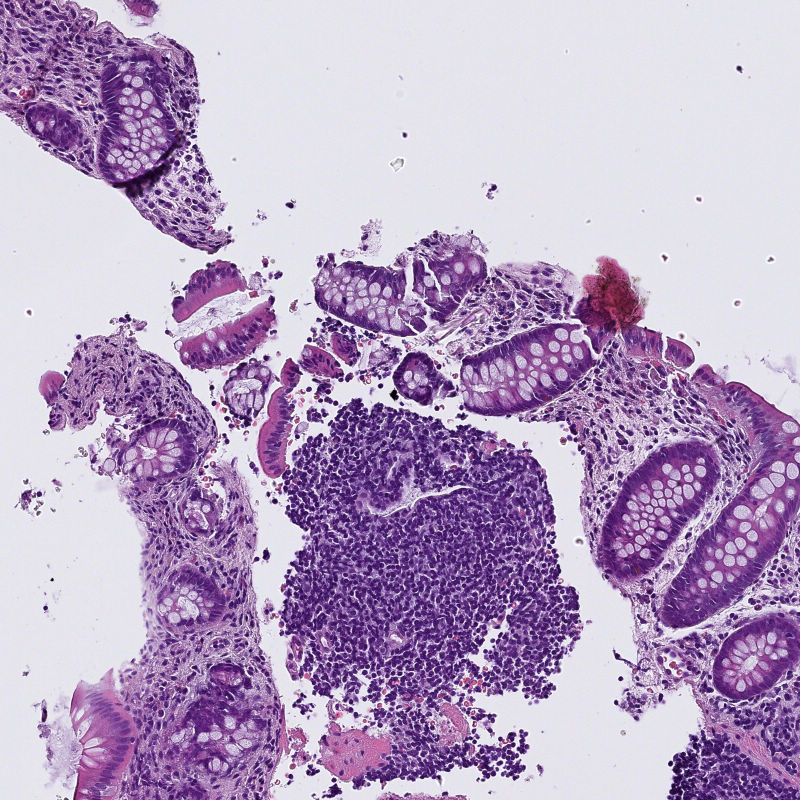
Colon biopsy, H&E, 10×.
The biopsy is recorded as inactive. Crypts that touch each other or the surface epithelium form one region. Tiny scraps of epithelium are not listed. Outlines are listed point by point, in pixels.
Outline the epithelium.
(26, 110) (25, 123) (30, 132) (41, 140) (59, 148) (69, 149) (81, 136) (82, 130) (78, 121) (53, 104) (38, 104)
(149, 50) (117, 56) (100, 78) (106, 121) (97, 168) (117, 189) (154, 177) (182, 138) (167, 105) (170, 78)
(117, 0) (135, 15) (150, 18) (159, 10) (159, 5) (154, 0)
(488, 267) (481, 255) (468, 245) (457, 246) (448, 256) (425, 260) (435, 280) (430, 278) (423, 261) (416, 261) (412, 266) (412, 291) (418, 298) (409, 302) (405, 295) (405, 270) (352, 261) (337, 265) (334, 255) (329, 253) (314, 281) (314, 298) (322, 310) (379, 334) (412, 336) (427, 327) (423, 320) (426, 314) (431, 320) (444, 322) (483, 281)
(57, 372) (49, 372) (41, 380) (40, 392) (48, 405) (51, 405) (54, 402) (65, 381) (65, 378)
(239, 269) (230, 262) (218, 260) (196, 271) (183, 289) (185, 294) (177, 296) (172, 303) (175, 320) (183, 322) (213, 300) (242, 290) (246, 282)
(268, 301) (234, 321) (184, 340) (178, 352) (183, 364) (198, 370) (250, 358) (230, 373) (223, 393) (228, 407) (244, 416) (255, 417) (264, 406) (267, 408) (268, 419) (259, 432) (257, 455) (264, 472) (274, 479) (285, 470) (286, 442) (292, 426) (290, 414) (294, 405) (284, 395) (296, 386) (303, 370) (332, 378) (342, 376) (343, 371) (332, 355) (308, 344) (296, 363) (291, 359) (285, 363) (279, 377) (252, 358) (276, 320) (272, 302)
(333, 333) (331, 336) (333, 351) (346, 364) (350, 366) (353, 365) (360, 355) (357, 351) (355, 340) (344, 334)
(413, 352) (402, 361) (393, 375) (393, 382) (404, 397) (426, 406) (434, 400) (444, 378) (428, 355)
(695, 355) (679, 340) (663, 338) (613, 314) (604, 303) (586, 301) (578, 308) (577, 323) (548, 324) (467, 357) (458, 390) (471, 413) (506, 417) (543, 406) (569, 390) (593, 366) (595, 354) (608, 340) (618, 338) (632, 356) (665, 360) (682, 369) (695, 362)
(708, 364) (692, 374) (714, 405) (748, 434) (754, 471) (698, 539) (665, 594) (662, 620) (674, 629) (695, 626) (737, 600) (778, 552) (799, 512) (799, 423)
(183, 421) (164, 418) (135, 431) (118, 452) (115, 463) (137, 489) (169, 482) (191, 468) (196, 440)
(198, 489) (192, 491) (181, 502) (179, 516) (190, 533) (195, 536) (207, 536) (220, 523) (221, 513) (214, 498) (204, 490)
(710, 446) (691, 440) (663, 447) (626, 480) (598, 547) (608, 573) (624, 582) (650, 573) (700, 514) (719, 479)
(175, 570) (156, 596) (157, 618) (172, 632) (213, 627) (226, 610) (226, 598) (215, 582) (188, 566)
(792, 621) (768, 614) (736, 631) (713, 664) (717, 690) (743, 701) (770, 689) (799, 660) (799, 630)
(112, 668) (99, 683) (81, 679) (73, 692) (70, 717) (82, 749) (73, 799) (116, 799) (136, 731) (114, 689)
(233, 664) (211, 669) (200, 698) (169, 725) (163, 737) (171, 759) (214, 782) (244, 769) (270, 732) (248, 698) (250, 679)
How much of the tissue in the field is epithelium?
About 30%.